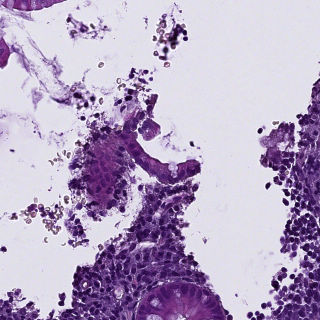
Colon biopsy, H&E, 10×.
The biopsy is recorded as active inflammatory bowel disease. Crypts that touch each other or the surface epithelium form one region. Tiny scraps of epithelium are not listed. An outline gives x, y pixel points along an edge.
Epithelium makes up about 20% of the tissue, in 4 regions, 2 cut by the border.
Epithelium:
0,6 14,12 31,12 46,9 68,0 0,0
157,95 149,96 144,101 147,105 145,110 130,116 119,131 102,138 83,159 81,181 90,197 98,204 103,204 113,193 119,178 119,160 124,151 150,176 166,184 181,182 199,172 200,165 197,161 189,159 184,162 163,162 146,153 136,140 138,134 145,140 150,140 159,132 159,126 152,116
293,123 282,122 261,140 261,143 266,147 266,152 260,159 264,166 271,167 274,170 285,170 290,166 294,153 287,149 294,144
136,319 226,319 221,303 210,290 182,282 162,285 150,293